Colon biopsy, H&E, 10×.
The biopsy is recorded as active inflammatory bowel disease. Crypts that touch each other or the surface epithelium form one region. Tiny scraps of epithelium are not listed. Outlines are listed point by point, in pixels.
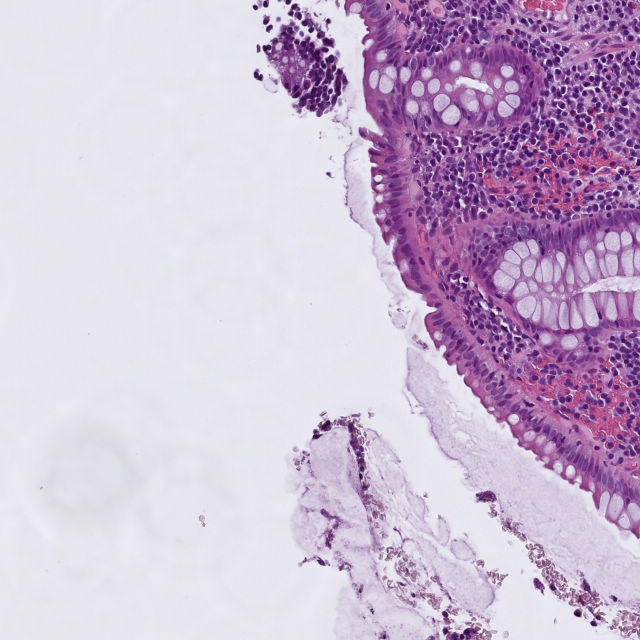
Epithelium makes up about 35% of the tissue, in 3 regions, 2 cut by the border.
Epithelium:
282,28 267,46 267,60 299,105 320,116 342,102 341,94 349,85 347,75 335,57 324,59 322,48 297,37 293,29
345,0 346,12 357,15 366,30 362,85 378,130 362,134 371,143 372,212 406,288 432,309 424,317 431,340 483,407 508,426 520,448 589,492 607,521 639,538 639,480 611,466 580,430 533,403 515,373 477,343 439,291 412,222 406,137 514,125 530,111 542,81 539,70 524,53 506,46 458,45 439,54 414,55 386,0
639,330 639,289 589,290 639,278 639,210 565,225 503,215 445,234 439,262 470,275 561,365 595,365 611,333